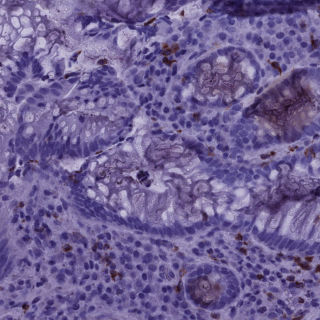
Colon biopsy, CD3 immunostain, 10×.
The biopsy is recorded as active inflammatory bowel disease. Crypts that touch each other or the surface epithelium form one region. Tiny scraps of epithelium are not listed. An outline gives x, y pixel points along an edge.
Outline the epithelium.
0,0 0,286 25,266 6,193 36,163 74,167 66,197 89,223 169,240 223,231 319,255 319,142 233,162 148,118 117,77 192,0
254,54 244,47 216,50 187,69 176,92 194,110 232,107 252,94 263,79
319,67 294,71 243,112 230,132 236,153 253,154 319,133
233,0 239,6 245,4 258,7 272,7 277,4 295,7 319,6 319,0
189,269 185,290 194,305 205,310 220,310 235,302 240,295 239,279 229,269 211,263 201,263
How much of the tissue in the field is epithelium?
About 60%.